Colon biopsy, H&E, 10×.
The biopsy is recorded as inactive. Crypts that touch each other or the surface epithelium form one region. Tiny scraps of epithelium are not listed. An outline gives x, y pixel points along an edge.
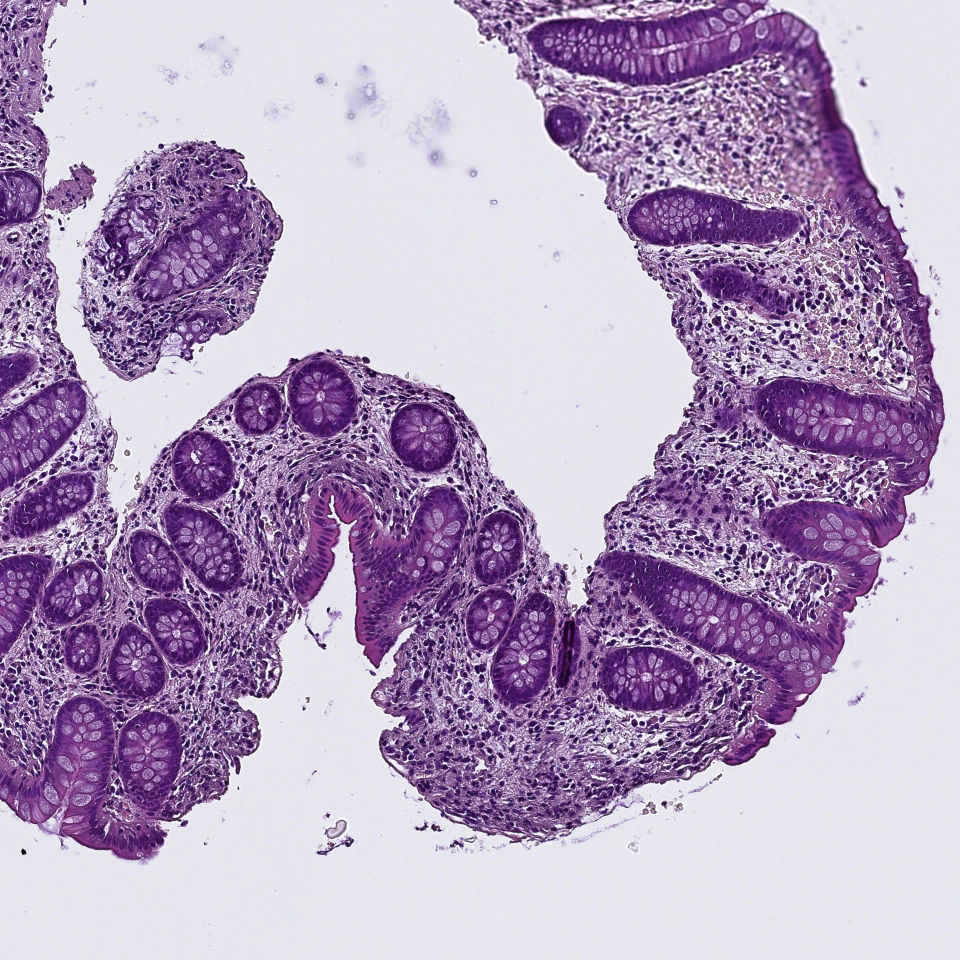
Epithelium:
552,19 528,36 541,58 575,75 634,87 666,86 755,56 779,55 791,98 817,128 818,161 838,210 876,247 912,357 916,393 909,401 881,393 851,394 832,384 778,379 754,397 759,420 788,443 819,453 886,460 888,488 865,509 803,500 760,516 758,524 771,539 804,559 836,569 831,595 814,624 796,625 762,602 649,555 616,551 600,562 609,578 675,635 766,677 767,689 753,724 723,754 724,763 737,766 770,743 775,727 792,720 831,670 846,640 844,613 851,613 857,599 871,590 881,550 910,522 905,498 929,481 946,418 932,366 931,303 906,257 909,248 867,176 843,120 818,32 788,11 768,13 771,0 720,0 710,9 650,20
559,105 548,113 545,127 554,142 567,146 584,136 588,123 586,118 575,108
26,171 9,169 0,172 0,233 5,228 28,222 41,207 42,184
252,219 243,199 229,189 160,241 154,207 131,201 116,212 96,241 94,267 121,284 145,257 133,293 140,301 158,304 219,280 243,247
628,215 628,226 640,240 661,247 762,246 790,238 800,225 799,217 788,209 753,210 725,196 684,186 643,196
79,383 56,382 0,420 0,494 46,464 83,423 89,398
30,355 13,353 0,357 0,400 20,385 35,367 35,361
224,313 217,310 197,311 172,324 169,331 180,340 181,359 190,362 194,356 194,344 202,344 228,328 230,321
267,383 258,383 248,387 238,397 235,404 235,420 248,435 259,437 269,434 282,416 283,404 280,395 273,386
314,360 293,375 288,400 294,419 304,430 328,438 354,418 358,396 341,367 329,360
700,277 701,287 711,297 723,302 745,303 768,320 783,318 792,304 790,298 777,287 731,267 718,267
93,482 83,473 64,474 29,493 12,512 8,538 30,539 78,514 94,497
130,539 130,566 146,587 163,593 177,589 184,565 216,592 227,593 241,585 244,560 235,535 201,509 172,505 165,510 169,543 150,530 139,530
196,431 179,442 171,466 181,490 195,500 206,503 226,494 233,483 235,467 219,439
325,480 311,490 306,507 308,543 291,566 288,585 297,601 313,599 334,565 341,525 348,525 356,588 355,634 366,657 379,666 401,633 402,605 449,574 462,547 468,511 453,489 439,486 422,500 408,535 393,537 379,527 364,496 345,483
405,406 391,423 391,446 415,472 423,475 439,472 450,463 457,447 454,425 447,414 430,403
45,556 24,554 0,562 0,659 20,636 53,563
93,562 80,561 54,577 42,600 47,620 58,626 68,625 103,601 105,579
93,625 77,627 64,643 65,662 78,674 85,675 93,671 102,657 103,640
176,600 156,599 147,606 148,633 129,624 118,636 110,654 108,673 117,688 131,699 144,700 163,689 168,675 163,657 184,666 195,662 207,646 203,627 196,616
476,598 466,630 476,649 493,653 491,678 501,703 513,709 533,701 549,681 555,655 557,682 570,684 582,650 580,629 570,621 555,646 557,613 547,596 533,593 520,606 502,589
504,512 492,514 483,522 473,547 472,568 477,578 486,583 498,582 513,574 522,559 523,536 516,520
0,753 0,800 20,818 39,825 59,815 61,835 128,861 149,859 163,846 166,834 155,819 183,754 179,726 165,713 139,714 116,742 107,708 78,696 57,714 41,774 29,775; excluding 115,754 118,755 119,771 127,789 128,796 131,801 144,813 145,818 143,820 134,822 116,821 108,814 106,810 107,798 111,782 113,758
393,713 394,717 404,718 409,726 416,729 421,727 426,719 422,709 417,706 405,706
599,672 609,701 627,711 672,712 699,698 701,680 695,669 662,648 622,647 606,657
Epithelium makes up about 40% of the tissue, in 25 regions, 6 cut by the border.